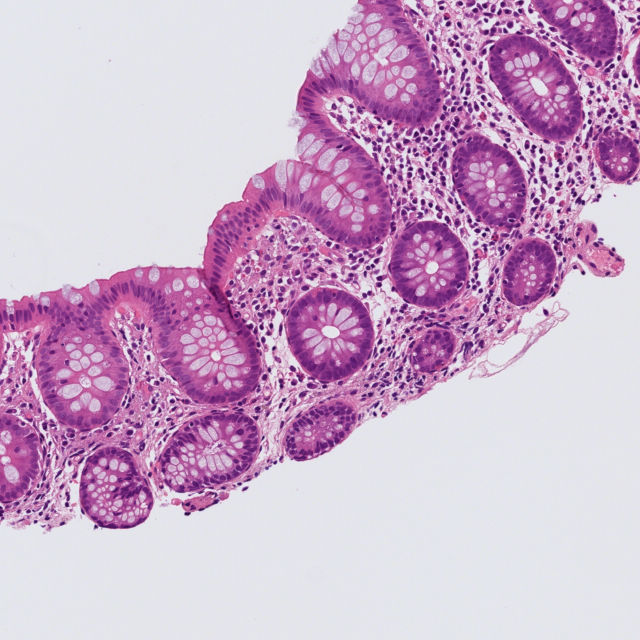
Colon biopsy, H&E, 10×.
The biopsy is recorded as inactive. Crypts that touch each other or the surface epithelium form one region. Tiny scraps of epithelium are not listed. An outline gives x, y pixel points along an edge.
Epithelium makes up about 50% of the tissue, in 13 regions, 4 cut by the border.
Epithelium:
402,0 358,0 359,22 346,38 334,38 332,50 313,63 298,93 298,141 305,144 300,156 256,175 241,199 217,214 199,266 139,266 83,287 0,299 0,376 6,340 36,330 40,342 32,364 47,406 66,426 87,431 103,425 118,411 129,384 130,368 112,326 116,310 127,303 148,326 158,362 192,400 221,406 250,395 260,380 262,355 228,299 226,283 268,222 297,215 338,243 363,250 380,243 392,223 392,200 379,165 332,123 328,103 350,97 378,118 414,128 431,123 440,111 439,76
500,40 490,51 489,69 506,105 542,137 570,139 584,118 583,98 555,53 531,37 514,34
531,0 542,17 581,54 603,60 616,53 618,28 604,0
423,221 409,226 398,238 389,270 395,288 404,299 423,308 437,309 451,303 464,290 470,270 469,257 459,238 446,225
473,134 453,156 454,187 480,221 495,229 511,229 527,205 524,172 509,151
539,239 518,244 504,265 502,292 507,300 520,307 532,306 544,299 557,270 552,250
608,132 597,144 597,163 607,177 614,182 622,183 635,175 639,167 639,151 627,136 619,132
316,289 290,310 287,341 313,377 325,382 344,380 369,361 376,338 374,323 365,306 347,291
445,330 427,332 411,349 411,363 421,372 426,373 436,372 452,361 457,345 454,336
0,415 0,503 20,498 37,480 41,444 30,426 14,416
108,446 85,463 79,482 80,505 100,527 135,527 149,517 155,503 153,492 134,456
257,424 245,414 224,411 187,421 158,458 156,478 180,494 237,480 260,450
355,408 346,401 330,401 301,412 286,428 283,447 298,462 324,454 354,430 358,418